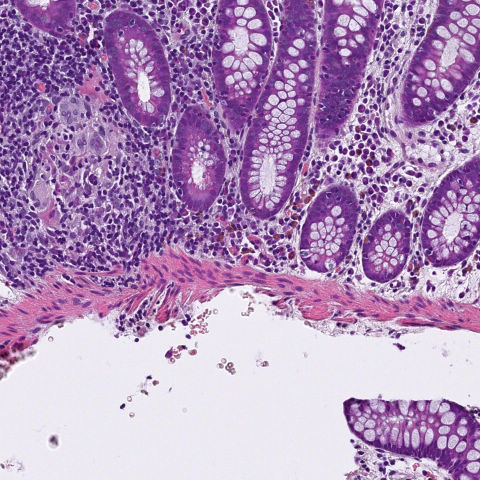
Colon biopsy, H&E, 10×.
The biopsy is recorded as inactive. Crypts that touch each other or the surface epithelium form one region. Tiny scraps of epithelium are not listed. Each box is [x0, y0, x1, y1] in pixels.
Epithelium:
[12, 0, 76, 32]
[103, 11, 173, 126]
[171, 107, 227, 212]
[212, 0, 319, 220]
[315, 0, 384, 137]
[400, 0, 479, 127]
[299, 186, 359, 274]
[362, 210, 413, 284]
[421, 154, 479, 268]
[343, 398, 479, 479]
Epithelium makes up about 35% of the tissue, in 10 regions, 6 cut by the border.